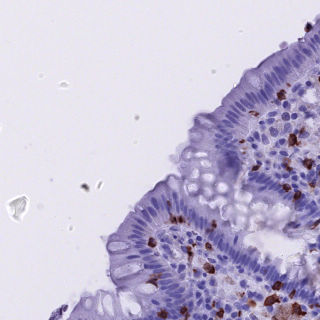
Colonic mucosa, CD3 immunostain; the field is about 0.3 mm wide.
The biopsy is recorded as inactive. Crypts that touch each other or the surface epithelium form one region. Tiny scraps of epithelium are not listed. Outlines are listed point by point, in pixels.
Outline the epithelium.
319,17 302,38 248,69 216,109 195,118 176,171 108,238 112,286 84,295 68,319 188,314 193,293 157,249 158,230 171,224 201,233 233,263 319,309 319,206 251,165 246,148 253,121 319,64; excluding 261,237 277,235 289,241 301,241 303,243 302,251 289,255 284,261 279,257 275,257 270,252 264,249 264,244 261,240
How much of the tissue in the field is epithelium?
About 65%.